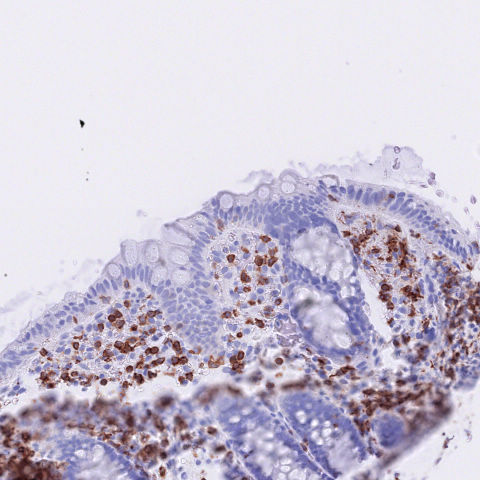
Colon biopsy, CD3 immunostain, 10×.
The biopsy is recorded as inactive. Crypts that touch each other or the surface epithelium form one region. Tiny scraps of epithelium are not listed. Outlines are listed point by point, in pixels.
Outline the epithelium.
(479, 243) (433, 203) (409, 191) (349, 178) (341, 182) (334, 174) (303, 178) (286, 170) (249, 193) (219, 192) (196, 213) (166, 226) (161, 239) (140, 244) (133, 258) (123, 248) (87, 291) (69, 293) (0, 354) (0, 389) (44, 341) (139, 286) (159, 299) (176, 333) (197, 352) (216, 354) (225, 330) (207, 255) (211, 244) (232, 227) (259, 230) (278, 242) (291, 315) (306, 342) (338, 362) (366, 355) (371, 342) (360, 260) (333, 218) (335, 208) (388, 215) (430, 246) (465, 263) (478, 258)
(57, 444) (66, 479) (151, 479) (116, 448) (90, 435) (73, 434)
(216, 401) (218, 421) (256, 479) (336, 479) (368, 459) (368, 449) (351, 420) (311, 391) (289, 391) (281, 404) (314, 461) (279, 420) (248, 396) (228, 392)
(386, 415) (382, 418) (378, 428) (380, 443) (387, 450) (398, 450) (408, 440) (408, 427) (400, 417) (394, 414)
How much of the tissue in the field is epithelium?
About 40%.